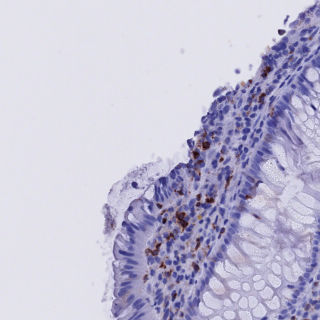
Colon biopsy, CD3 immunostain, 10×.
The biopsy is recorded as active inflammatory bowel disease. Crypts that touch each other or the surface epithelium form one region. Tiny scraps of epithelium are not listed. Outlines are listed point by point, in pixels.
Epithelium:
(319, 54) (268, 115) (181, 319) (289, 319) (319, 263)
(183, 166) (165, 176) (150, 178) (122, 215) (112, 245) (115, 319) (158, 319) (147, 295) (145, 243) (159, 214) (188, 186)
Epithelium makes up about 55% of the tissue, in 2 regions, 2 cut by the border.